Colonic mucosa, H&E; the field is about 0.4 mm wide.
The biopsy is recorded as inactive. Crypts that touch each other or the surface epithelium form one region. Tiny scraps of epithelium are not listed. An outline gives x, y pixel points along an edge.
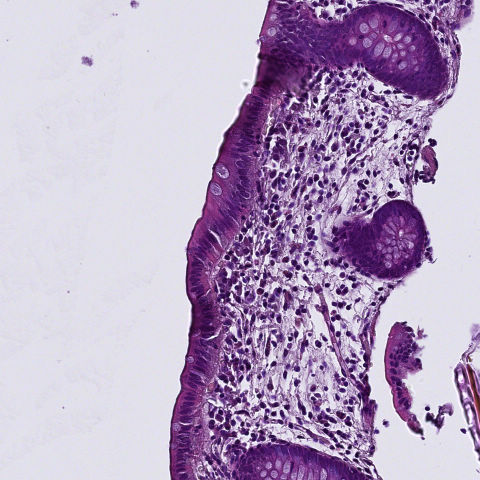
Epithelium makes up about 35% of the tissue, in 4 regions, 2 cut by the border.
Epithelium:
(409, 12) (375, 3) (341, 21) (321, 22) (310, 12) (306, 0) (269, 1) (259, 36) (256, 81) (224, 136) (202, 215) (186, 249) (185, 286) (191, 321) (176, 415) (170, 425) (171, 479) (198, 479) (208, 433) (205, 403) (223, 343) (213, 273) (253, 206) (259, 183) (258, 156) (272, 107) (316, 68) (361, 65) (384, 84) (421, 99) (438, 96) (450, 78) (430, 29)
(429, 237) (419, 210) (410, 202) (396, 200) (370, 218) (356, 217) (334, 226) (327, 243) (361, 272) (392, 280) (407, 276) (419, 266)
(398, 322) (387, 341) (384, 355) (385, 379) (392, 394) (393, 406) (401, 419) (415, 431) (419, 428) (417, 415) (412, 411) (413, 397) (405, 381) (418, 372) (423, 363) (412, 328) (405, 322)
(237, 464) (237, 479) (369, 479) (335, 456) (288, 442) (250, 449)